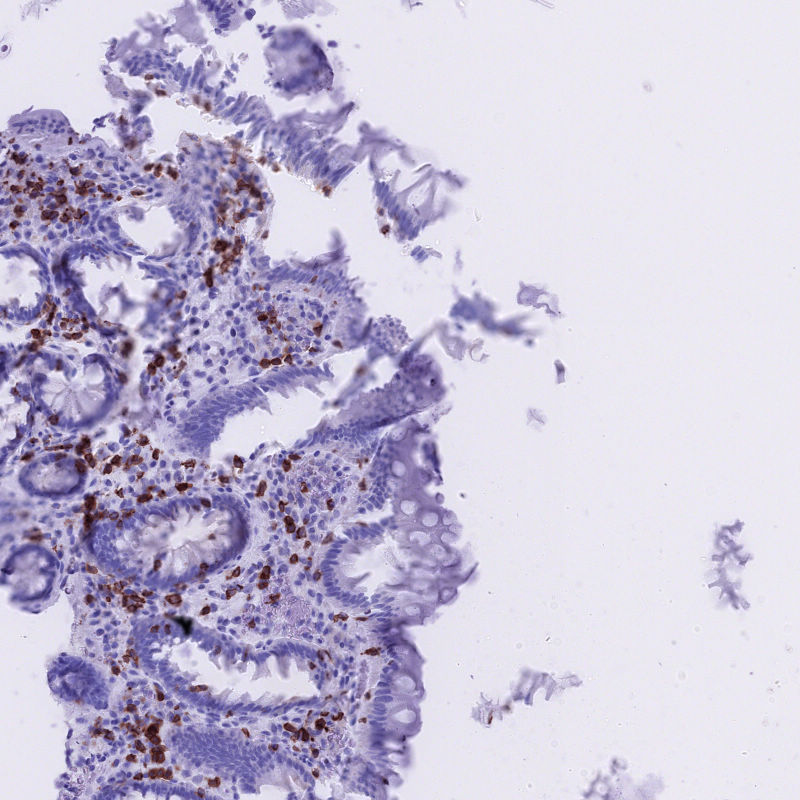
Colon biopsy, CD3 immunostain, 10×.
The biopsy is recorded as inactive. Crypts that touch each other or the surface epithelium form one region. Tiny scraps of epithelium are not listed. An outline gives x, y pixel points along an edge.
Epithelium:
9,119 9,134 23,140 38,140 52,152 60,153 74,144 75,132 67,117 59,110 26,110
106,53 106,88 111,87 110,64 117,62 123,72 142,78 159,97 186,95 217,119 236,126 248,124 242,133 248,145 260,136 261,155 271,161 279,160 287,170 310,179 325,194 332,193 367,158 379,209 393,222 401,241 414,240 447,214 449,200 436,196 441,182 451,190 461,187 460,180 451,172 430,166 421,169 415,181 399,190 400,170 387,171 380,162 391,152 405,160 405,146 373,131 363,132 356,144 340,142 337,133 350,112 347,103 323,112 302,110 276,119 266,102 243,90 227,95 225,89 233,82 232,76 225,69 222,78 214,80 223,62 208,43 200,15 209,20 218,35 225,36 242,22 241,0 196,0 194,4 187,1 174,10 172,24 143,25 113,43; excluding 166,37 178,35 190,45 196,48 199,48 201,50 201,52 192,65 186,66 182,61 177,59 178,55 183,51 184,46 175,44 170,47 168,43 165,41
281,29 264,50 272,86 288,99 328,90 333,71 318,41 301,27
198,198 186,185 175,185 162,204 177,229 171,241 163,242 151,253 131,238 119,222 121,215 129,221 144,219 145,210 129,204 120,205 102,217 109,243 72,244 58,257 52,270 43,257 27,245 2,249 0,253 9,261 11,274 19,273 24,261 37,267 29,274 36,279 40,289 34,294 34,303 21,304 17,296 1,299 0,320 19,325 37,320 48,308 55,284 72,307 102,335 123,335 127,330 123,321 141,308 143,319 136,332 146,338 152,337 167,320 175,319 181,312 180,286 164,264 189,255 195,249 203,215; excluding 142,256 143,258 136,262 136,266 144,272 142,279 152,279 155,281 155,285 147,290 146,297 141,301 133,299 129,296 123,282 115,285 108,282 104,284 98,292 97,301 100,308 98,310 86,297 84,292 86,281 85,272 81,265 87,259 98,268 103,265 108,268 112,268 111,261 114,260 118,267 124,264 126,272 129,273 132,271 133,257
334,231 329,250 309,260 272,260 256,246 249,262 260,280 302,288 328,302 338,314 340,350 368,348 340,392 339,412 292,446 346,454 379,449 355,511 372,515 389,505 391,513 377,521 343,523 328,539 318,566 326,596 366,631 375,664 359,733 359,763 323,798 316,792 320,776 279,746 237,730 188,727 171,734 168,743 185,766 216,775 243,794 257,795 269,785 284,791 284,799 391,799 389,791 402,783 400,772 412,763 410,741 422,722 423,660 410,628 451,603 471,576 454,545 456,516 428,489 440,479 440,458 429,431 416,420 444,395 442,367 429,354 405,350 411,338 398,318 366,315 359,294 363,284 348,275 345,245; excluding 389,536 397,543 396,548 401,555 398,557 393,551 390,553 390,563 393,568 388,581 378,585 369,596 366,594 367,587 363,586 362,583 370,577 370,573 365,572 355,576 351,576 350,573 354,569 358,556 385,543 385,537; excluding 405,350 402,356 403,367 401,373 384,386 369,389 368,386 377,379 373,370 375,363 384,355 391,355
129,374 100,354 72,360 45,350 25,354 25,380 10,390 12,401 0,405 0,472 38,414 62,430 92,428 114,409
23,342 0,342 0,391 9,376 12,362 19,356 25,346
331,364 326,361 311,362 303,366 293,365 209,393 195,407 184,413 172,435 170,446 184,455 207,457 211,446 219,439 231,419 256,408 264,411 271,409 269,394 288,398 300,387 320,394 321,383 335,382
18,475 20,486 31,496 62,499 82,490 87,479 87,469 73,456 50,453 29,462
250,519 233,495 183,496 92,522 81,540 103,571 153,590 173,591 203,580 240,555 251,536; excluding 208,530 207,533 199,539 186,539 176,547 173,547 171,544 170,537 177,531 177,525 179,522 185,521 190,523 194,519 198,518 201,520 203,526
37,543 13,549 0,567 0,584 9,589 11,600 22,605 46,601 55,588 56,558
130,634 145,671 193,706 228,716 315,707 332,679 323,651 299,642 255,651 189,618 139,620; excluding 172,649 178,646 177,652 183,658 188,658 192,651 190,643 194,642 198,649 207,654 211,662 227,672 237,671 244,673 248,665 252,664 254,666 252,675 254,680 270,674 269,662 271,660 278,673 284,678 289,676 291,665 294,663 300,672 305,672 317,692 310,696 294,695 290,697 283,694 270,695 265,693 255,699 247,692 237,695 230,689 217,693 212,687 197,682 198,673 182,670 176,662 171,661
52,661 46,681 54,696 82,709 103,710 107,707 111,682 99,669 80,657 65,653
92,799 136,799 139,796 144,799 148,797 154,799 171,799 173,797 177,799 232,799 202,789 173,785 161,781 131,780 118,785 105,786
Epithelium makes up about 45% of the tissue, in 14 regions, 7 cut by the border.